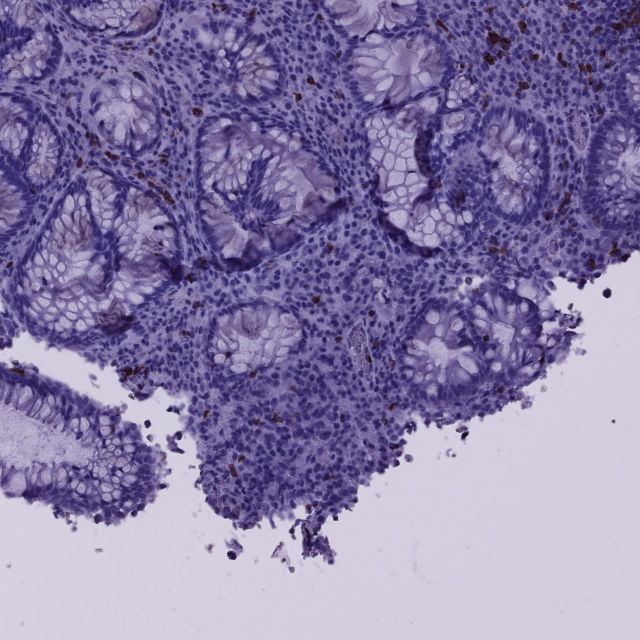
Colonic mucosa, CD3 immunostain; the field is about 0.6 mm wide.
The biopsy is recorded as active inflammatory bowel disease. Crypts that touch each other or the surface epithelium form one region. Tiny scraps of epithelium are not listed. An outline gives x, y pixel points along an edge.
Epithelium makes up about 50% of the tissue, in 13 regions, 7 cut by the border.
Epithelium:
(0, 90) (0, 247) (33, 219) (33, 196) (51, 188) (69, 164) (65, 139) (26, 95)
(0, 0) (0, 84) (39, 85) (59, 68) (63, 45) (45, 13) (34, 7) (33, 0)
(50, 0) (77, 27) (111, 38) (136, 38) (152, 31) (169, 0)
(132, 71) (103, 81) (89, 97) (87, 114) (109, 145) (131, 155) (143, 155) (160, 144) (164, 117) (158, 88) (143, 72)
(186, 23) (200, 56) (227, 87) (232, 100) (258, 106) (284, 94) (289, 86) (287, 70) (278, 50) (263, 35) (227, 19) (194, 17)
(220, 111) (195, 134) (193, 206) (211, 252) (229, 268) (245, 270) (288, 252) (334, 220) (347, 195) (324, 155) (297, 127) (274, 117)
(315, 0) (344, 44) (362, 163) (395, 243) (438, 257) (465, 248) (485, 223) (537, 218) (551, 187) (545, 122) (508, 103) (489, 107) (473, 70) (428, 27) (423, 0)
(635, 57) (616, 77) (618, 111) (592, 136) (578, 193) (590, 224) (606, 232) (639, 235) (639, 57)
(99, 165) (56, 201) (5, 300) (29, 333) (63, 348) (124, 333) (182, 276) (183, 237) (169, 207)
(0, 363) (0, 406) (59, 429) (92, 451) (85, 463) (33, 460) (22, 467) (0, 455) (0, 488) (8, 496) (53, 503) (95, 523) (115, 524) (165, 495) (166, 457) (123, 419) (119, 406)
(6, 307) (0, 310) (0, 349) (10, 347) (12, 338) (17, 336) (21, 329) (14, 320) (13, 314)
(280, 301) (263, 297) (239, 301) (217, 311) (207, 322) (203, 363) (222, 394) (237, 401) (269, 397) (280, 385) (286, 365) (306, 350) (308, 333) (303, 318)
(584, 320) (555, 305) (556, 286) (547, 271) (520, 268) (482, 283) (466, 302) (435, 297) (424, 303) (403, 331) (397, 368) (414, 400) (449, 407) (488, 383) (509, 386) (543, 377) (585, 333) (575, 329)